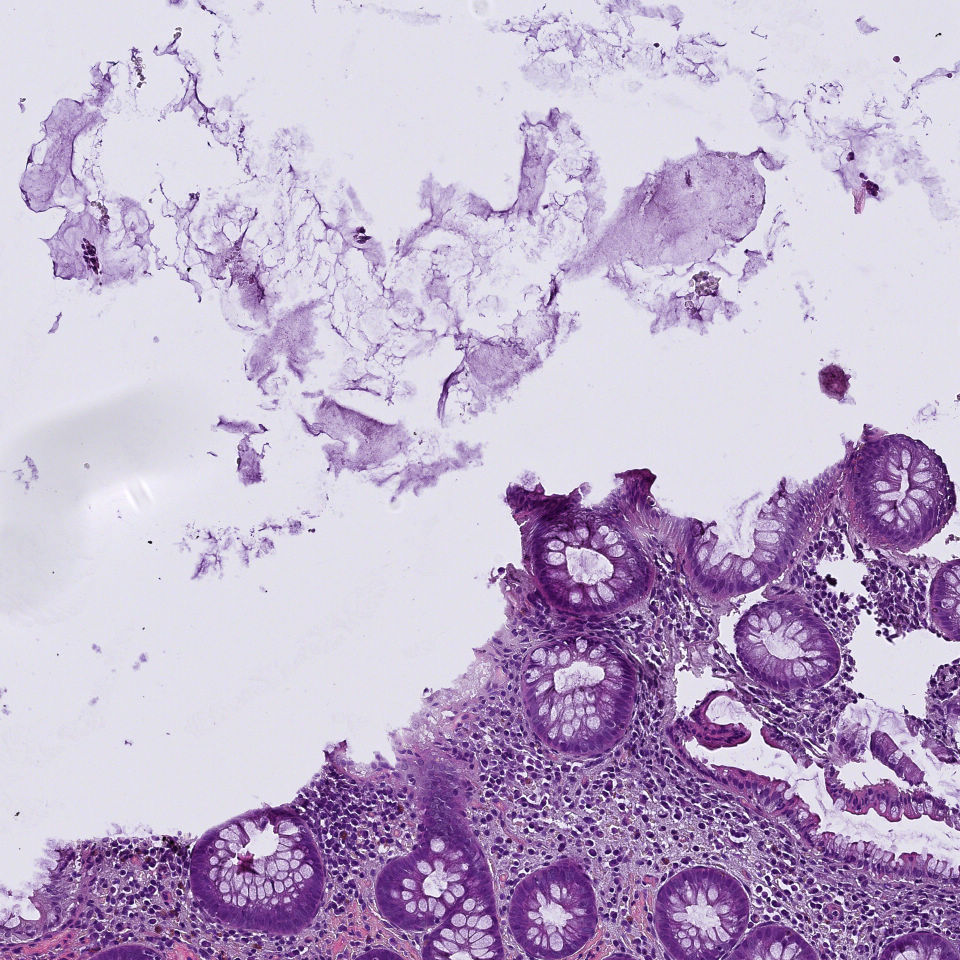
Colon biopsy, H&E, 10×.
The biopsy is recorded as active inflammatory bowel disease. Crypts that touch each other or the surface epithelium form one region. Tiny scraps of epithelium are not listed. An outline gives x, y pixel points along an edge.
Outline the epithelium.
957,507 947,468 932,449 871,423 857,441 844,445 845,456 811,483 780,487 759,514 776,526 754,532 748,556 729,552 718,558 716,535 700,521 664,509 647,470 621,474 620,485 591,508 581,505 577,492 546,494 524,485 508,488 505,499 546,598 558,610 583,617 623,611 647,596 655,572 637,529 671,545 698,591 719,603 775,580 825,511 835,508 835,499 872,545 901,551 938,533; excluding 569,551 594,551 602,555 609,562 612,570 602,579 594,582 585,582 577,579 570,571
558,633 541,641 518,668 529,723 544,743 565,754 608,751 627,732 637,667 619,638; excluding 556,687 555,672 566,669 575,662 585,662 589,666 600,667 603,670 604,675 601,679 592,678 587,674 582,675 579,672 576,672 565,678 565,681 559,690
747,610 735,626 734,643 755,682 779,691 813,690 836,674 841,656 833,636 800,597 772,596
958,558 944,564 936,574 930,590 930,613 940,630 950,640 959,642
425,752 415,766 417,844 379,875 377,904 404,930 432,929 422,959 506,959 490,869 468,821 466,781 449,760
666,724 666,737 690,767 722,788 756,803 772,818 792,828 809,848 824,859 882,878 959,888 959,864 955,866 950,860 938,859 929,853 913,851 897,855 871,841 847,841 837,833 822,831 818,814 787,781 733,766 713,764 709,769 705,765 707,761 691,757 685,742 693,738 709,750 742,744 749,739 751,733 741,723 718,724 706,715 709,704 717,696 726,695 733,699 737,697 736,691 712,691 695,707 689,720 674,718
762,725 761,735 767,744 786,752 805,767 810,765 812,760 799,739 770,724
816,758 816,763 824,772 826,791 841,811 863,816 872,809 894,823 903,817 915,820 927,816 959,831 959,809 949,807 944,800 924,790 902,790 891,783 849,788 839,778 836,766 848,760 860,761 868,750 897,776 913,786 919,785 924,778 923,772 886,733 879,730 868,732 858,723 846,724 838,737
906,716 905,724 911,730 910,734 912,737 916,738 920,736 922,739 922,746 925,749 930,750 942,761 952,765 959,765 958,755 952,749 945,747 938,739 932,736 929,733 926,724 922,720 910,714
64,851 60,851 56,863 47,868 45,882 34,891 30,901 39,916 36,919 28,919 21,915 11,914 0,919 0,934 9,938 29,940 45,935 61,924 70,901 68,875 70,859
210,830 190,857 191,888 201,907 240,930 296,935 311,925 324,899 326,871 297,813 258,809; excluding 273,827 273,832 278,836 278,844 272,854 256,858 251,852 243,851 250,842 251,836 256,831 263,832 269,825
572,860 531,874 511,901 509,924 530,955 563,959 583,948 596,930 598,906 591,882
657,895 659,938 675,959 718,959 730,949 727,959 818,959 789,928 760,927 741,940 751,907 741,885 722,871 687,869
92,959 164,959 157,952 143,945 119,946
946,939 933,932 921,931 890,944 880,959 959,959
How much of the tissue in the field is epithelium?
About 30%.